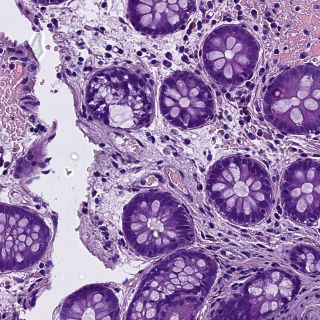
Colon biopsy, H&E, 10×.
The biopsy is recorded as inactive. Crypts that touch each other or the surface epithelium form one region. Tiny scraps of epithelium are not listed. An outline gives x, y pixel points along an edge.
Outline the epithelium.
(91, 78) (85, 89) (85, 106) (97, 122) (120, 133) (139, 131) (151, 122) (153, 104) (142, 76) (125, 67) (107, 67)
(127, 16) (139, 33) (160, 38) (184, 28) (197, 3) (196, 0) (129, 0)
(183, 70) (173, 73) (163, 82) (159, 92) (159, 109) (168, 123) (187, 131) (202, 127) (212, 118) (215, 102) (208, 85) (194, 73)
(225, 25) (205, 39) (202, 62) (218, 84) (233, 87) (252, 76) (258, 63) (259, 45) (254, 36) (241, 26)
(311, 64) (287, 69) (266, 91) (265, 117) (283, 133) (305, 136) (319, 130) (319, 67)
(0, 202) (0, 272) (29, 270) (47, 252) (51, 231) (33, 210)
(43, 143) (35, 143) (16, 162) (14, 177) (17, 181) (28, 178) (47, 164) (47, 153)
(138, 194) (123, 212) (126, 239) (142, 257) (166, 257) (143, 276) (124, 319) (199, 319) (216, 262) (201, 249) (186, 248) (196, 231) (178, 199) (160, 190)
(224, 157) (206, 178) (208, 198) (223, 217) (246, 226) (259, 223) (271, 212) (274, 202) (269, 174) (251, 157) (241, 154)
(319, 247) (298, 244) (285, 254) (281, 265) (260, 270) (222, 302) (210, 319) (270, 319) (283, 313) (297, 299) (303, 279) (319, 277)
(313, 159) (293, 163) (285, 171) (280, 195) (285, 212) (300, 224) (319, 218) (319, 162)
(120, 303) (107, 286) (88, 284) (63, 302) (59, 319) (121, 319)
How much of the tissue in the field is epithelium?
About 40%.